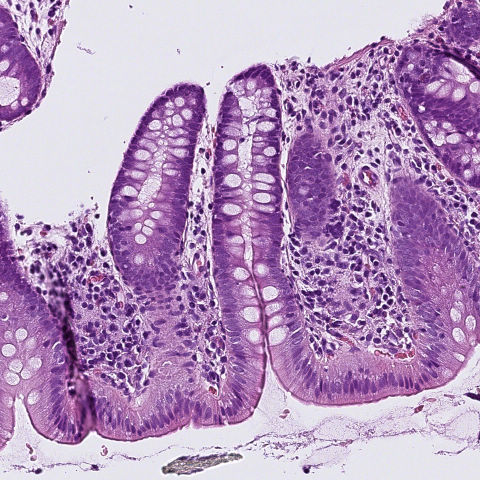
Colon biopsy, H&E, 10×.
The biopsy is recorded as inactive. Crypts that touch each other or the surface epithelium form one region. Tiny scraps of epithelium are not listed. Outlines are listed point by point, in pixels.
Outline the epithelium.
479,271 440,206 410,177 396,177 392,246 413,312 415,356 321,362 282,266 281,93 269,68 252,66 229,82 214,140 211,251 229,356 224,386 208,391 190,377 128,391 125,399 95,384 70,392 74,336 18,264 0,211 0,451 14,429 17,399 41,435 75,445 91,432 132,443 191,425 239,424 258,407 269,368 296,399 321,407 443,387 479,345
0,5 0,79 13,78 19,82 16,99 9,104 0,103 0,121 11,122 27,115 35,106 43,79 11,14
190,83 176,85 149,107 111,190 106,222 111,254 124,280 142,293 172,293 180,279 179,248 207,112 204,91
308,125 294,139 285,179 295,226 305,236 318,238 336,207 337,187 322,137
408,46 395,76 420,135 454,177 479,189 479,66 458,51
458,7 450,15 448,32 459,43 469,45 479,40 479,11 470,7
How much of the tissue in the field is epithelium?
About 50%.